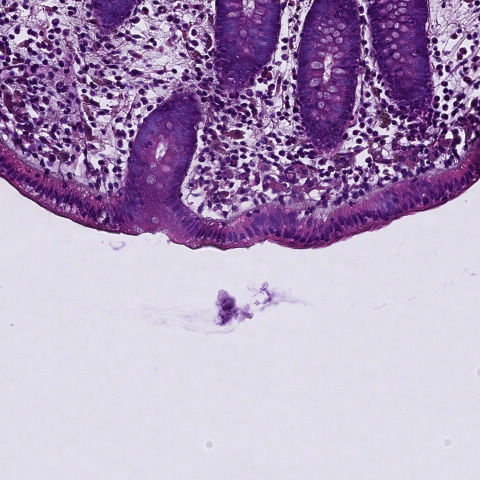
Colon biopsy, H&E, 10×.
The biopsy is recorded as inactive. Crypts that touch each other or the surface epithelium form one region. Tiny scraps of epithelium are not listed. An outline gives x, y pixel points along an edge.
Epithelium:
0,137 0,177 48,212 102,232 165,234 195,250 246,249 265,242 296,250 321,249 440,207 479,180 478,141 453,168 389,186 330,212 272,204 224,221 204,217 184,201 183,183 198,147 202,116 191,92 176,93 140,125 124,183 111,197 39,169
92,9 100,28 114,30 126,20 140,0 92,0
281,0 215,0 213,62 228,89 245,87 270,62 279,43
356,0 315,0 300,36 296,102 305,133 321,151 341,145 354,113 362,54
367,0 372,52 391,97 412,109 424,108 435,88 427,34 430,0
Epithelium makes up about 40% of the tissue, in 5 regions, 5 cut by the border.